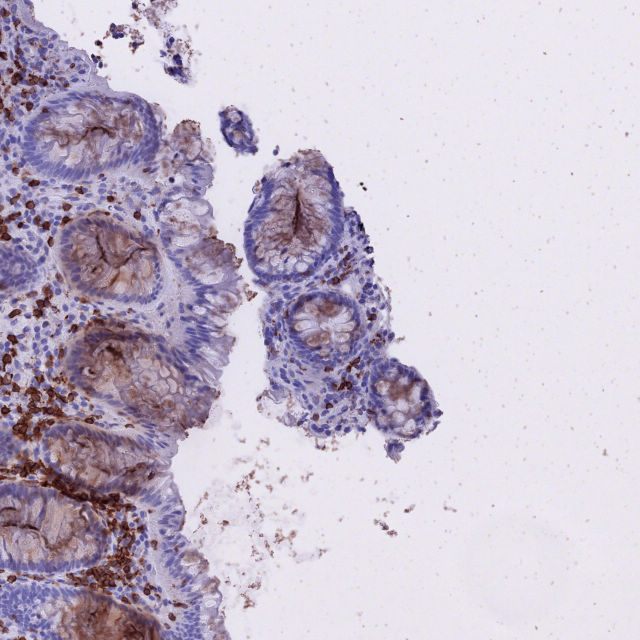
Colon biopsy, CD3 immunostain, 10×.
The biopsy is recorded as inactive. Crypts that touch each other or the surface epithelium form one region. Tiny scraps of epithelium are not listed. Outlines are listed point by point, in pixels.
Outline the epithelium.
92,73 95,86 56,94 26,118 22,153 36,173 69,183 115,173 163,183 177,174 155,215 184,299 169,342 141,330 93,329 69,347 70,380 129,417 134,430 64,423 43,435 39,449 50,468 149,512 153,558 173,609 156,615 91,589 31,585 0,594 0,616 44,639 232,639 220,582 183,532 187,509 171,465 178,442 208,415 236,343 229,319 242,301 239,264 217,236 205,197 213,167 200,123 184,119 169,131 158,103 113,91
224,106 218,113 219,130 223,140 232,148 237,157 239,155 255,155 258,151 257,143 259,140 255,135 249,116 233,104
0,245 0,291 21,292 33,286 39,278 39,267 36,262 25,253
60,232 58,259 68,280 84,296 148,307 165,294 169,286 165,263 157,247 135,231 106,217 78,216
314,148 278,159 251,189 244,249 252,271 268,283 306,280 344,240 342,193 333,167
334,291 304,295 296,300 286,317 295,351 315,373 326,373 342,365 355,354 366,335 365,320 357,302
387,357 371,372 369,415 380,430 392,436 384,447 395,461 404,448 398,439 417,439 430,423 434,399 428,384 415,370 401,364 397,358
0,484 0,569 54,575 90,567 108,554 110,536 85,503 30,483
0,426 0,463 6,463 15,459 21,453 22,446 11,432
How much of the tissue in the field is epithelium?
About 55%.